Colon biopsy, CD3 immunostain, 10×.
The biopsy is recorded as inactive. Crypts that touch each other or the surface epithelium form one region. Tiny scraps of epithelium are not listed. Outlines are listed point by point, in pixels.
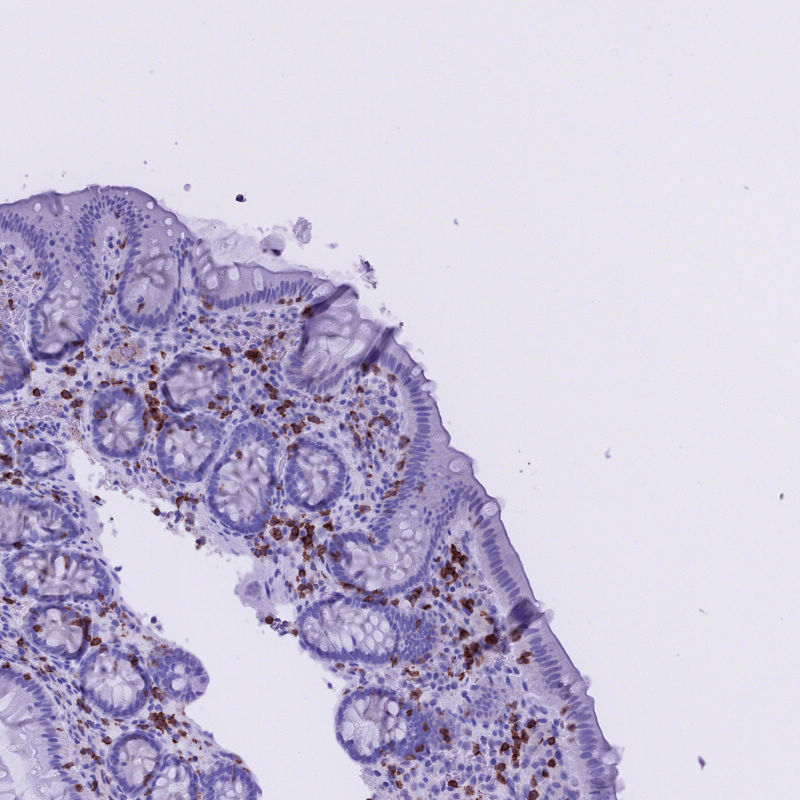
Epithelium makes up about 50% of the tissue, in 17 regions, 7 cut by the border.
Epithelium:
(0, 206) (0, 241) (24, 255) (42, 294) (30, 317) (31, 347) (39, 359) (62, 359) (89, 341) (99, 319) (98, 257) (113, 227) (122, 247) (117, 306) (130, 324) (168, 325) (189, 275) (202, 302) (217, 309) (293, 302) (304, 308) (298, 347) (286, 367) (297, 387) (322, 393) (353, 370) (395, 383) (407, 415) (400, 479) (368, 531) (337, 536) (329, 546) (329, 565) (352, 594) (334, 592) (308, 603) (297, 618) (300, 643) (321, 659) (374, 665) (429, 659) (438, 645) (436, 624) (421, 612) (399, 609) (393, 598) (426, 576) (435, 550) (453, 530) (468, 529) (507, 612) (526, 677) (564, 718) (584, 799) (615, 799) (619, 757) (603, 736) (586, 680) (537, 606) (500, 504) (476, 479) (471, 460) (451, 446) (421, 366) (394, 329) (360, 311) (353, 288) (298, 269) (223, 263) (212, 241) (130, 187) (44, 192)
(0, 324) (0, 394) (4, 394) (26, 382) (29, 364) (15, 336)
(161, 378) (164, 400) (177, 411) (214, 407) (229, 392) (228, 372) (218, 359) (181, 355)
(0, 490) (0, 547) (73, 541) (78, 536) (78, 526) (65, 511) (47, 501)
(23, 448) (20, 464) (30, 476) (48, 478) (66, 468) (63, 454) (49, 444) (28, 443)
(104, 392) (91, 410) (94, 446) (110, 457) (134, 457) (146, 447) (148, 417) (144, 404) (129, 389)
(212, 419) (172, 418) (159, 434) (157, 446) (160, 466) (166, 474) (180, 481) (198, 480) (206, 472) (222, 441) (222, 429)
(258, 423) (248, 423) (233, 433) (208, 486) (215, 515) (246, 534) (262, 530) (270, 518) (276, 460) (283, 446) (271, 430)
(303, 438) (289, 448) (288, 494) (296, 505) (306, 510) (328, 508) (342, 493) (346, 464) (332, 447) (314, 438)
(21, 552) (5, 565) (5, 576) (13, 588) (45, 602) (25, 619) (28, 634) (46, 652) (76, 659) (89, 645) (90, 623) (65, 601) (104, 598) (110, 590) (109, 576) (95, 559) (50, 547)
(0, 756) (0, 799) (24, 799) (23, 794) (13, 786) (11, 774)
(0, 665) (0, 701) (8, 701) (0, 711) (9, 745) (27, 764) (26, 777) (34, 798) (89, 799) (72, 767) (57, 710) (44, 689) (24, 673)
(103, 647) (82, 665) (80, 688) (106, 714) (133, 716) (150, 695) (149, 676) (131, 655)
(111, 751) (109, 768) (116, 781) (134, 797) (198, 799) (193, 770) (148, 734) (127, 735)
(157, 653) (151, 661) (151, 668) (168, 696) (185, 704) (205, 692) (207, 674) (193, 656) (179, 649) (164, 649)
(205, 779) (207, 799) (258, 798) (258, 788) (252, 776) (240, 766) (222, 763)
(501, 689) (490, 682) (477, 686) (455, 717) (422, 710) (382, 688) (358, 691) (338, 709) (337, 738) (360, 762) (374, 762) (386, 755) (416, 756) (450, 745) (466, 725) (493, 717) (501, 705)